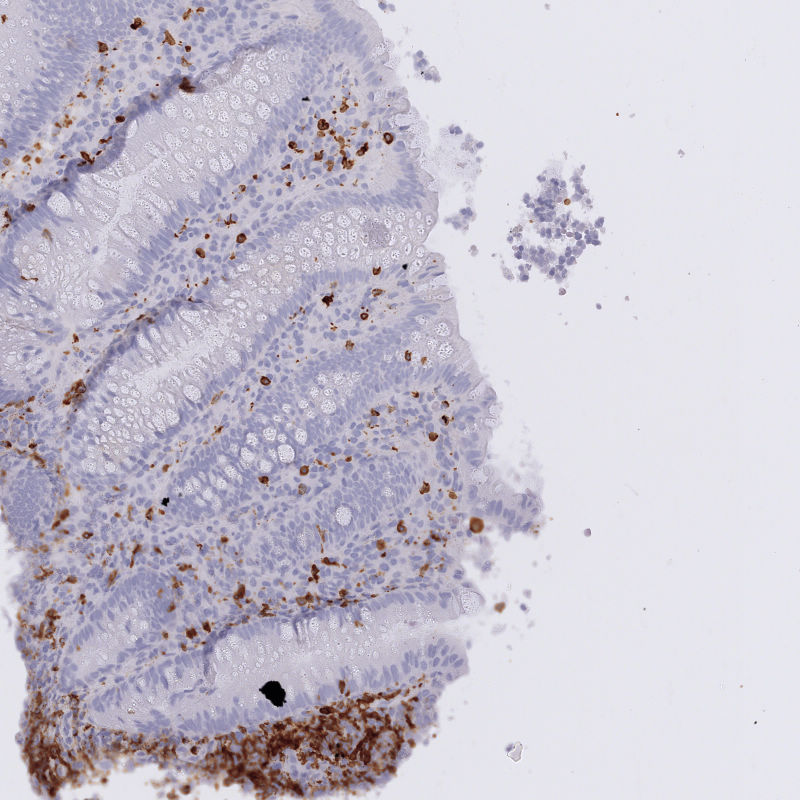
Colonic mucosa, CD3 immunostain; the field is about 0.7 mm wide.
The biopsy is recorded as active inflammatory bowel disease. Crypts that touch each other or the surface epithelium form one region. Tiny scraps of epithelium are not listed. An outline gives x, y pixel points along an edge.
Epithelium:
14,211 0,249 0,406 32,409 60,383 75,339 99,334 147,291 187,226 263,170 349,65 383,143 380,170 290,205 195,289 131,323 90,369 66,417 67,471 91,496 119,492 317,294 386,284 399,292 398,315 309,359 194,451 165,489 167,517 186,527 225,517 385,395 431,389 454,405 464,480 425,450 369,455 313,505 277,516 260,541 261,564 287,575 435,490 508,535 539,530 541,494 518,492 490,463 501,405 460,333 445,257 425,245 449,152 426,152 428,126 398,82 394,44 358,0 298,0 305,22 238,44 197,74 172,74 120,111 102,153 70,161
0,175 41,136 95,55 186,0 0,0
553,254 545,248 537,251 530,249 525,252 521,258 522,260 528,263 533,263 537,266 541,266 551,262 553,259
24,471 0,477 1,518 16,545 40,515 47,494 44,480
163,576 146,569 128,576 82,622 59,667 65,695 86,693 166,638 177,622 178,605
486,599 459,571 309,614 220,628 199,647 117,680 82,716 158,742 175,732 217,737 406,682 441,690 470,672 467,651 445,626
Epithelium makes up about 60% of the tissue, in 6 regions, 3 cut by the border.